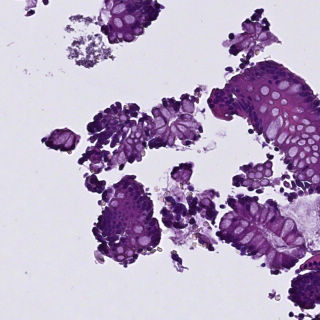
Colonic mucosa, H&E; the field is about 0.3 mm wide.
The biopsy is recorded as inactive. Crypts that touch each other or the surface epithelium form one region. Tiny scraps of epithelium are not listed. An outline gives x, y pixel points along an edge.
Epithelium:
(201, 94) (183, 93) (178, 99) (165, 97) (149, 114) (142, 112) (136, 103) (113, 104) (96, 114) (88, 124) (92, 145) (78, 163) (88, 163) (89, 170) (95, 174) (115, 168) (122, 171) (127, 164) (140, 162) (147, 149) (172, 149) (178, 143) (189, 148) (199, 141) (204, 131) (195, 117)
(102, 31) (114, 43) (128, 42) (157, 18) (159, 6) (154, 0) (103, 0) (102, 11) (107, 21)
(212, 93) (208, 102) (215, 116) (245, 119) (282, 155) (301, 186) (319, 194) (319, 99) (302, 78) (266, 60)
(262, 9) (257, 9) (242, 24) (243, 31) (240, 34) (229, 35) (229, 51) (232, 55) (245, 52) (245, 59) (249, 61) (264, 46) (276, 41) (268, 20) (263, 17)
(55, 130) (48, 138) (49, 148) (63, 153) (71, 152) (76, 148) (80, 141) (77, 134) (68, 129)
(132, 176) (125, 176) (106, 192) (106, 207) (93, 229) (99, 251) (122, 263) (151, 251) (162, 235) (152, 200)
(269, 154) (264, 162) (243, 165) (241, 173) (232, 177) (234, 187) (246, 188) (256, 195) (241, 194) (228, 202) (229, 209) (221, 217) (218, 234) (240, 253) (256, 260) (262, 258) (269, 268) (288, 270) (306, 255) (308, 246) (294, 219) (276, 202) (259, 201) (266, 187) (279, 183) (273, 178) (273, 156)
(318, 251) (315, 251) (301, 267) (305, 273) (298, 276) (291, 282) (291, 287) (289, 290) (290, 299) (296, 305) (305, 310) (312, 309) (319, 303)
Epithelium makes up about 60% of the tissue, in 8 regions, 3 cut by the border.